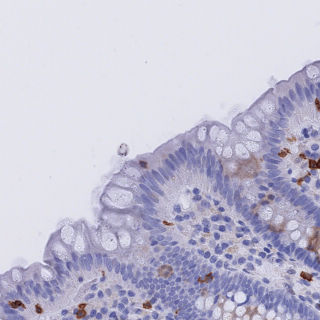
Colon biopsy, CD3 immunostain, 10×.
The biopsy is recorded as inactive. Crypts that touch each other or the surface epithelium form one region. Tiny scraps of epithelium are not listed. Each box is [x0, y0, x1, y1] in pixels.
Epithelium:
[0, 59, 319, 319]
Epithelium makes up about 75% of the tissue, in 1 region, 1 cut by the border.